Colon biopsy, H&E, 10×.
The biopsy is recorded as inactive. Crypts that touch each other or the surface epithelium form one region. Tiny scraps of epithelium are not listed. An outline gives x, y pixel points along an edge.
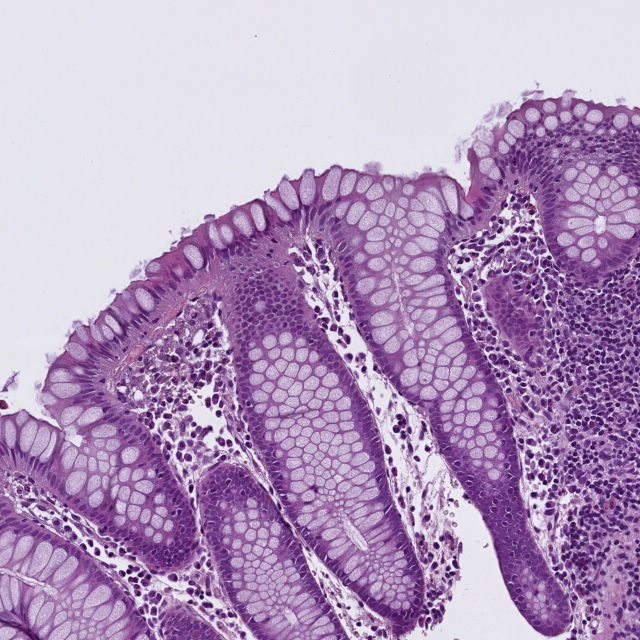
Epithelium:
639,107 531,99 470,148 467,187 445,173 309,170 207,221 70,335 42,389 50,419 26,410 0,415 0,639 157,639 100,565 20,513 6,486 13,473 27,474 153,569 178,571 193,560 198,528 187,494 109,380 194,296 220,308 238,401 283,507 237,465 217,466 199,485 202,526 234,609 256,639 350,639 293,525 396,636 415,627 425,576 393,499 374,414 289,259 303,239 330,247 358,332 399,394 428,418 488,528 518,610 540,634 562,634 569,601 529,528 508,404 466,322 448,249 522,187 567,274 592,284 626,263 639,245
499,277 484,292 486,309 522,359 532,367 539,366 544,350 542,325 512,278
161,616 165,639 225,639 210,624 181,605 168,608
Epithelium makes up about 65% of the tissue, in 3 regions, 2 cut by the border.